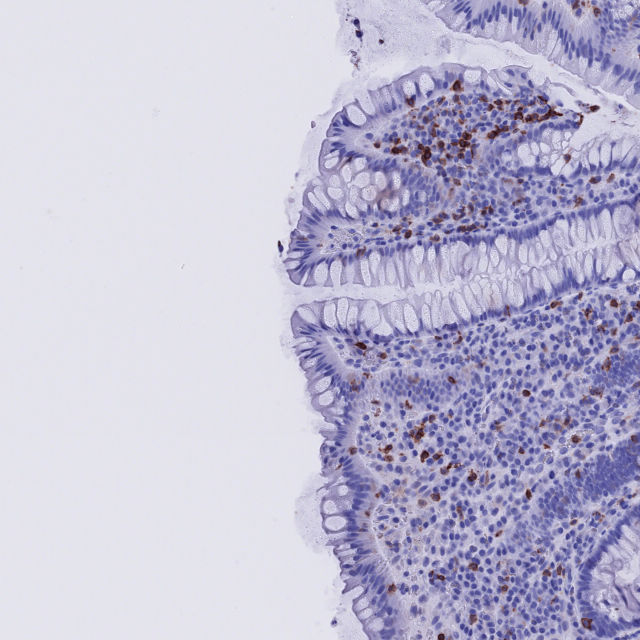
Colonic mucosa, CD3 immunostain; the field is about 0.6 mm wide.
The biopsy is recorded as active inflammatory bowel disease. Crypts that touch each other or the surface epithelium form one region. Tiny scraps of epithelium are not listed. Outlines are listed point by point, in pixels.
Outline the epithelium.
528,66 422,66 348,103 318,145 317,172 283,260 289,279 309,291 332,292 296,308 292,350 310,405 323,421 321,524 367,639 408,639 409,617 371,528 377,482 357,453 357,423 365,411 384,404 407,411 445,406 459,397 467,380 449,370 352,371 329,339 389,343 454,333 579,290 639,281 639,195 487,235 374,245 352,253 322,251 333,225 414,219 449,201 430,172 357,147 356,135 443,93 547,91 549,83 537,84
417,0 455,33 516,45 639,109 639,0 600,0 583,23 550,1
639,137 603,133 576,141 578,122 545,123 488,147 481,163 490,175 513,179 536,175 569,182 613,172 639,174
639,349 633,352 618,353 606,361 596,375 595,381 601,389 620,387 639,378
639,433 622,442 613,452 599,456 549,489 536,502 532,512 513,528 495,550 495,555 509,556 532,545 557,521 612,496 626,484 638,479
639,504 579,572 576,598 583,627 602,638 639,628
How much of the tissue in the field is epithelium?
About 45%.